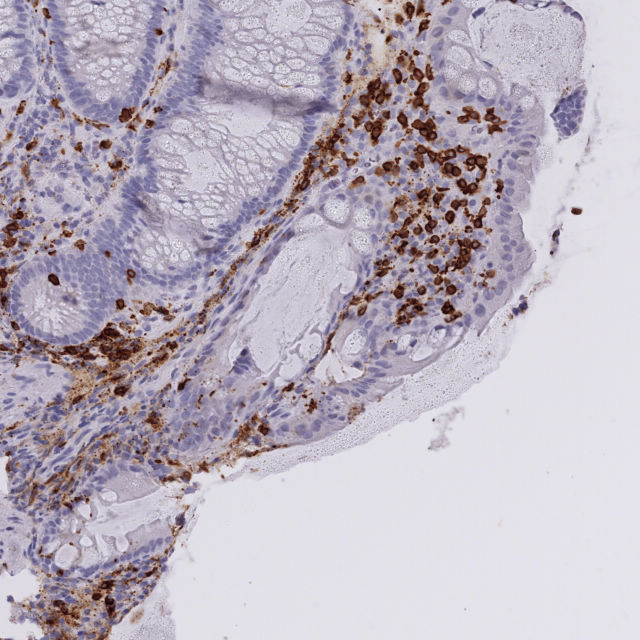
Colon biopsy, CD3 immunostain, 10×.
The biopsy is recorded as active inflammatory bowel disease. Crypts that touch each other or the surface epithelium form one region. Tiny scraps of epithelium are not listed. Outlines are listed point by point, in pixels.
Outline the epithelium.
(357, 0) (193, 0) (133, 173) (86, 240) (35, 257) (3, 286) (14, 328) (79, 346) (220, 266) (337, 110)
(29, 0) (0, 0) (0, 99) (3, 101) (17, 99) (35, 80)
(43, 0) (55, 68) (73, 109) (104, 125) (135, 115) (157, 75) (173, 0)
(554, 0) (443, 0) (432, 23) (427, 78) (437, 97) (478, 108) (505, 146) (489, 220) (493, 264) (474, 303) (413, 321) (364, 303) (391, 208) (378, 188) (328, 182) (267, 248) (178, 385) (176, 453) (213, 448) (248, 413) (271, 425) (267, 438) (280, 448) (366, 444) (376, 435) (373, 409) (514, 299) (536, 262) (524, 216) (549, 128) (563, 140) (576, 136) (589, 98) (585, 84) (568, 86) (548, 111) (535, 81) (517, 79) (512, 38) (528, 9)
(164, 477) (135, 460) (103, 468) (43, 524) (38, 566) (62, 580) (86, 581) (172, 547) (174, 526) (160, 513) (121, 536) (110, 531) (113, 507) (156, 494)
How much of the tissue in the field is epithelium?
About 55%.